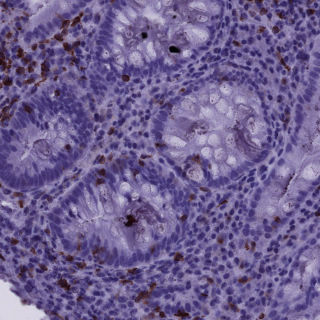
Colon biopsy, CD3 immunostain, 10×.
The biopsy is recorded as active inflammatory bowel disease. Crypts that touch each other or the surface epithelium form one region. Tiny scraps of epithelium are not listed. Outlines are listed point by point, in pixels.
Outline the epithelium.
76,89 48,83 6,117 0,131 0,178 17,190 49,185 85,155 94,123
6,0 24,17 26,21 22,38 29,44 48,39 51,34 67,25 94,1
91,97 103,100 132,78 170,75 216,42 225,0 111,0 92,50
253,74 215,71 183,88 157,111 152,122 154,144 191,186 224,187 271,154 275,115 262,81
319,40 293,102 287,150 243,211 240,238 250,247 277,234 319,189
152,161 121,157 95,168 61,200 49,226 66,252 130,267 182,241 193,218 192,195
319,229 305,241 279,283 269,319 319,319
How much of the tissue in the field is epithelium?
About 50%.